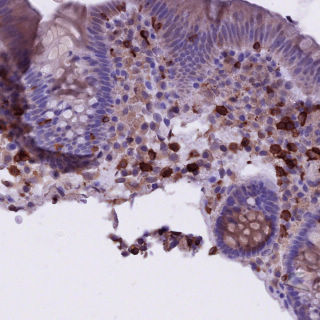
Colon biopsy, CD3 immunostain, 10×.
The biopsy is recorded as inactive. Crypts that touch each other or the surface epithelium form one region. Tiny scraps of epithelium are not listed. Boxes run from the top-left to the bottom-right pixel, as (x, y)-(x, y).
Epithelium:
(0, 0)-(319, 173)
(214, 175)-(279, 259)
(284, 208)-(319, 319)
Epithelium makes up about 45% of the tissue, in 3 regions, 2 cut by the border.